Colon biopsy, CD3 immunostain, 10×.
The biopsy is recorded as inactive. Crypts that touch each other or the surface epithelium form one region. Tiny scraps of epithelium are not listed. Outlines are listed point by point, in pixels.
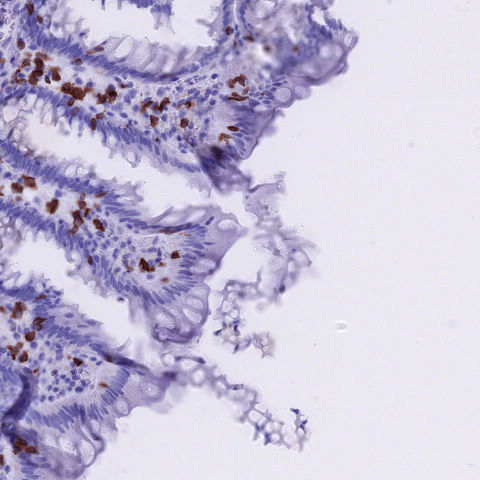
Epithelium makes up about 60% of the tissue, in 2 regions, 2 cut by the border.
Epithelium:
(327, 0) (219, 0) (211, 9) (213, 19) (198, 21) (212, 45) (189, 49) (150, 42) (142, 55) (137, 40) (124, 55) (117, 54) (123, 37) (88, 43) (89, 29) (82, 26) (82, 17) (72, 17) (67, 5) (71, 0) (26, 1) (19, 31) (38, 48) (101, 72) (168, 81) (208, 69) (224, 49) (235, 19) (270, 60) (245, 65) (235, 76) (229, 94) (220, 101) (218, 131) (194, 162) (131, 126) (92, 115) (47, 89) (22, 87) (0, 93) (0, 151) (12, 165) (41, 181) (99, 200) (131, 226) (166, 233) (172, 244) (167, 275) (145, 286) (96, 251) (74, 227) (0, 197) (0, 293) (28, 303) (35, 329) (57, 345) (90, 350) (106, 362) (93, 393) (38, 409) (33, 407) (36, 388) (31, 373) (0, 358) (0, 430) (14, 458) (13, 479) (78, 478) (104, 451) (119, 418) (189, 386) (206, 386) (242, 405) (250, 393) (190, 352) (209, 315) (208, 282) (225, 252) (245, 232) (234, 217) (214, 205) (169, 208) (152, 216) (143, 206) (138, 183) (105, 179) (92, 166) (39, 151) (30, 141) (28, 117) (34, 112) (41, 118) (48, 115) (60, 135) (69, 135) (74, 128) (82, 136) (86, 130) (97, 135) (112, 155) (120, 154) (133, 166) (146, 159) (162, 173) (182, 174) (200, 191) (230, 192) (243, 183) (240, 165) (259, 140) (273, 132) (283, 110) (308, 96) (311, 86) (335, 75) (355, 36) (329, 15); excluding (30, 234) (33, 241) (43, 239) (61, 248) (67, 261) (74, 265) (70, 276) (80, 277) (102, 296) (112, 295) (126, 302) (130, 316) (138, 317) (146, 326) (151, 346) (159, 354) (160, 364) (147, 366) (139, 353) (131, 357) (125, 345) (116, 345) (103, 332) (99, 322) (81, 313) (76, 305) (67, 303) (62, 291) (42, 276) (31, 275) (21, 281) (21, 273) (11, 269) (11, 257)
(115, 0) (120, 9) (125, 4) (138, 9) (148, 9) (157, 28) (168, 25) (173, 16) (173, 5) (170, 0)